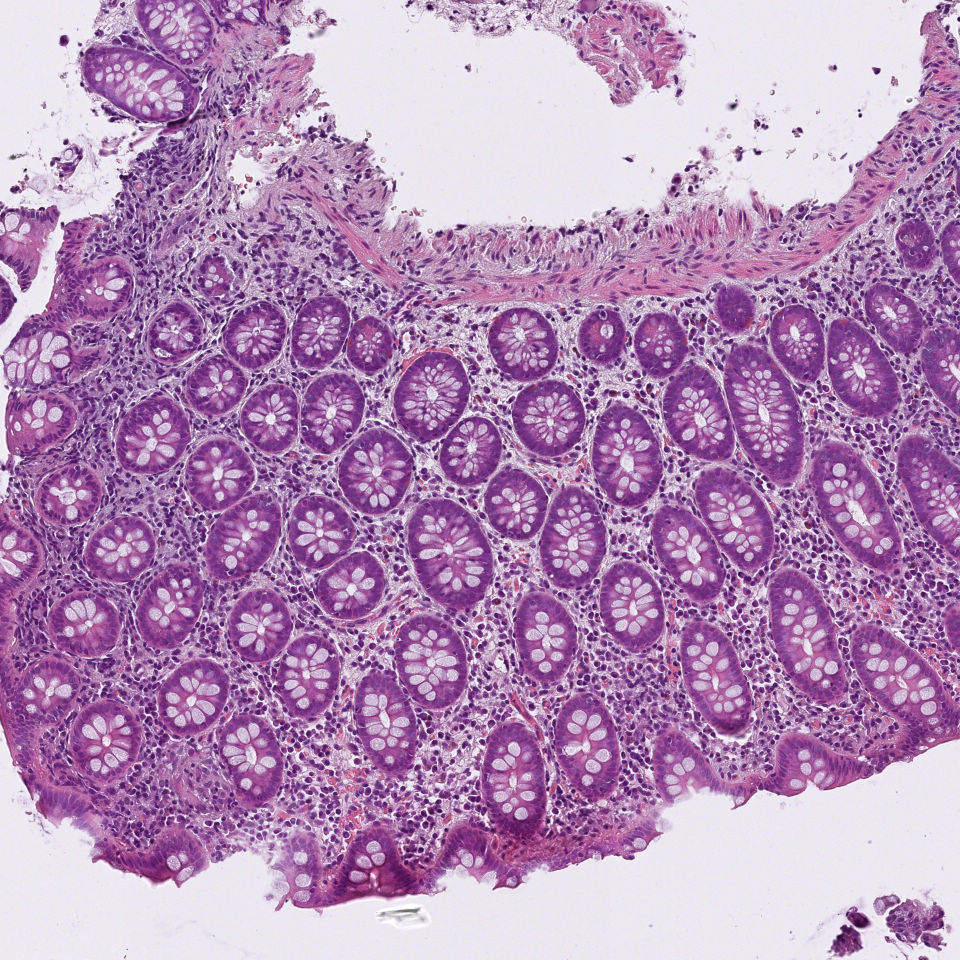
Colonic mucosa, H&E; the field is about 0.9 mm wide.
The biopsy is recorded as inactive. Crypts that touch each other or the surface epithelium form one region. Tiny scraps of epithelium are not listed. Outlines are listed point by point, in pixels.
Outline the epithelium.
139,0 139,24 171,62 142,49 100,45 85,54 83,76 94,92 145,123 181,120 194,111 199,98 181,67 197,66 208,57 214,24 198,0
209,0 227,28 256,29 267,21 269,0
56,206 7,208 0,214 0,261 12,269 24,291 38,273 50,233 58,225 63,231 49,301 40,314 22,325 1,357 3,376 12,389 5,413 6,469 15,459 35,460 67,437 75,410 45,390 87,372 103,355 98,348 80,348 70,336 70,328 79,321 98,322 115,315 134,286 129,268 117,258 82,263 87,221 60,221
212,252 200,262 194,273 194,281 203,295 219,297 229,292 233,273 226,258
959,220 951,222 940,236 940,249 936,246 935,236 928,224 922,221 910,221 905,224 896,236 896,245 906,265 917,271 929,269 934,265 940,251 946,267 959,284
0,273 0,325 1,325 11,314 14,305 14,293 9,283
182,302 171,304 162,310 148,329 152,355 167,364 184,360 194,353 204,333 199,316 190,306
279,308 260,302 242,309 231,320 223,340 232,360 214,356 188,379 187,395 196,410 206,415 228,412 239,403 248,383 239,366 255,370 279,355 288,326
362,390 348,376 325,375 309,388 301,410 292,390 269,385 248,401 241,426 248,440 267,453 283,451 300,429 309,446 329,454 358,429 365,409
299,313 292,329 292,351 302,366 322,368 344,346 352,364 367,374 389,362 394,341 380,320 368,316 351,328 348,307 334,296 316,297
426,352 398,383 393,398 397,418 419,440 442,440 439,463 448,479 463,487 476,486 496,470 502,457 501,436 485,418 462,417 471,387 461,362 445,350
517,307 494,320 488,346 502,371 527,382 544,376 555,366 559,344 554,330 538,311
543,381 518,396 513,421 516,433 530,450 554,457 580,440 587,417 580,398 560,381
610,308 592,312 582,322 578,334 579,346 585,356 602,366 621,355 626,340 624,322
657,312 648,314 639,325 634,349 645,371 653,378 662,379 682,364 688,346 678,320
667,387 663,419 687,453 721,461 730,455 737,434 749,457 776,482 790,482 801,471 805,437 799,403 765,351 743,345 730,354 724,374 727,402 714,377 700,366 685,370
730,285 719,292 715,301 715,313 726,330 740,333 749,327 756,309 747,292 736,285
770,328 774,353 797,379 813,381 826,367 839,398 857,413 877,419 894,409 900,398 898,380 874,339 859,325 835,322 825,337 819,320 801,305 781,310
875,285 865,295 865,310 869,320 895,350 904,354 912,353 922,335 924,323 914,301 897,288 885,284
940,327 925,340 922,363 932,390 959,417 959,334
0,502 0,723 12,762 37,810 55,824 68,818 74,828 86,832 96,858 156,885 171,880 180,887 208,864 195,837 171,831 146,852 126,852 109,841 82,796 48,782 40,761 40,736 72,709 80,679 71,666 56,659 40,661 23,673 13,668 17,595 36,574 42,553
83,466 60,469 40,485 36,505 42,516 57,525 70,526 87,520 96,511 102,488 94,473
163,397 154,397 138,405 119,430 117,456 122,465 134,473 163,473 181,458 190,441 190,425 184,413 173,401
214,439 202,445 190,459 186,480 190,494 204,508 219,511 235,506 217,521 205,550 210,572 228,581 255,572 268,559 278,542 282,518 279,507 266,494 237,503 251,486 254,471 237,444 229,439
306,498 295,508 289,523 293,553 313,570 331,567 317,586 319,601 327,612 344,620 368,614 379,603 387,582 380,564 365,552 347,554 356,530 342,507 320,496
382,429 362,435 339,466 339,482 350,502 358,510 374,516 385,514 399,504 410,484 414,466 400,440
428,500 408,523 408,548 418,579 435,601 467,609 483,598 493,579 491,546 465,509 447,499
501,472 484,496 492,526 516,542 541,531 540,562 556,585 573,589 590,581 608,545 606,526 590,493 568,487 549,507 547,495 533,477 517,469
618,403 598,421 591,449 595,478 608,498 632,508 646,502 661,481 664,471 661,445 640,413
719,468 706,472 695,491 705,525 687,510 667,506 657,513 652,528 657,555 668,572 702,602 715,598 725,580 719,547 751,571 768,560 775,545 772,518 759,495 740,477
828,444 815,456 810,475 822,517 857,560 890,570 902,541 876,478 852,449
911,436 900,448 899,477 926,531 959,560 959,469 928,439
72,594 61,601 50,616 53,640 70,653 85,657 107,651 120,632 116,611 97,594
134,516 113,520 88,544 86,562 103,579 116,583 127,581 152,564 157,548 153,533 145,522
184,565 169,567 151,584 139,604 138,628 146,641 155,647 176,646 189,634 200,614 204,586 200,577
250,591 234,607 228,631 232,643 244,658 263,663 276,657 285,647 291,633 292,617 285,603 275,593
306,635 296,640 281,659 276,689 294,715 311,718 331,703 339,686 341,667 339,655 331,643 315,635
419,615 400,629 394,659 412,697 429,709 443,710 453,705 467,686 467,653 449,625 436,617
528,595 515,620 517,648 527,672 549,683 561,678 573,661 578,632 563,605 544,594
620,562 602,582 600,613 617,642 638,651 662,634 666,612 661,591 650,574 631,562
959,703 946,693 935,671 916,652 886,630 866,625 853,638 852,658 866,689 900,724 894,743 858,758 834,753 811,737 795,734 779,745 776,765 768,775 727,782 683,735 671,731 655,743 656,786 670,804 689,795 691,787 696,793 706,788 710,793 729,796 738,808 758,791 792,797 802,793 809,783 823,791 879,774 892,763 910,762 931,748 959,739
694,623 682,637 680,646 686,688 715,728 727,735 737,734 747,727 754,702 749,684 726,636 714,626
788,570 769,588 775,649 800,690 819,704 831,704 848,691 837,630 814,584
103,701 82,713 72,730 70,746 83,774 108,783 117,780 135,761 142,733 126,707
209,660 197,659 183,665 160,690 160,716 166,726 184,736 199,734 222,713 229,694 229,679 220,666
241,715 223,729 218,738 218,755 239,798 246,805 257,807 271,800 279,789 284,758 269,724 252,715
662,818 654,809 618,834 578,848 547,850 541,843 548,803 546,765 535,737 521,725 509,722 488,740 481,785 492,821 503,835 526,848 516,862 500,858 479,823 469,819 451,832 434,864 421,871 408,870 391,835 376,827 356,837 327,887 323,886 319,845 305,834 295,835 284,845 275,868 283,876 293,904 316,911 369,897 430,894 439,887 440,878 454,871 480,882 491,878 496,889 515,889 542,865 558,870 610,855 631,859 660,834
373,674 358,687 354,701 356,731 372,762 387,774 406,772 415,759 418,723 407,696 394,680
582,694 561,710 554,747 572,785 587,799 598,801 615,788 621,767 615,725 605,706 594,696
874,899 876,914 885,916 885,924 897,940 907,945 921,942 929,948 941,949 943,939 938,931 945,927 945,912 938,904 928,907 918,899 902,901 894,893
857,906 851,906 844,912 846,922 839,928 840,932 830,946 830,950 841,957 849,956 863,948 860,930 866,929 872,924 871,920
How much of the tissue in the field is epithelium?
About 45%.